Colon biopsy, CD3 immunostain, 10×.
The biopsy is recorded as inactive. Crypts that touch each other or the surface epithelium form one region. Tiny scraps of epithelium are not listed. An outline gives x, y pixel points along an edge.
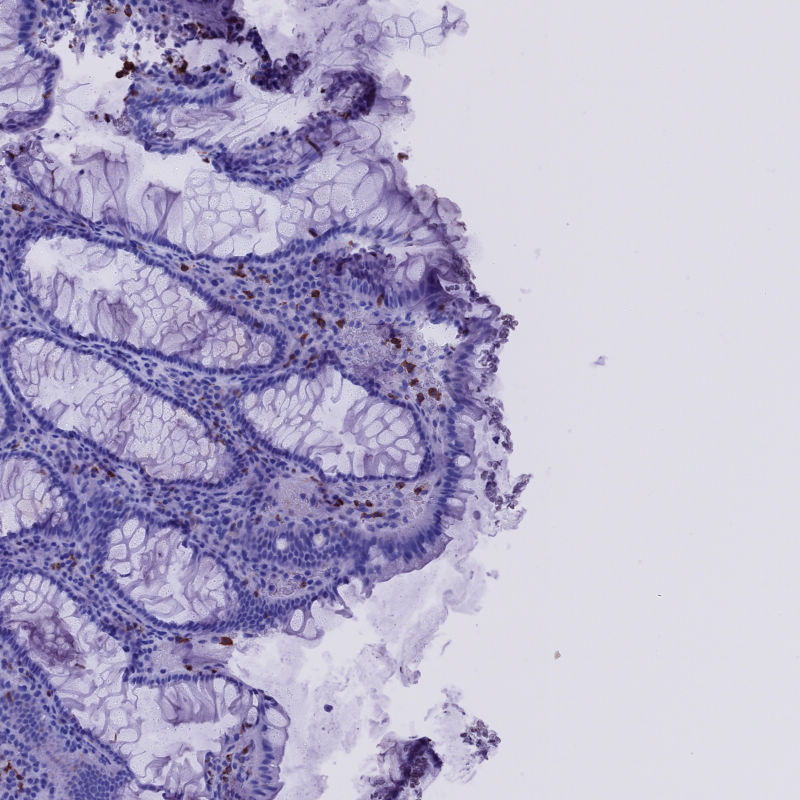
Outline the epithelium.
(370, 18) (343, 21) (350, 69) (321, 78) (325, 113) (290, 136) (254, 131) (247, 107) (255, 99) (240, 83) (198, 94) (131, 89) (111, 123) (116, 134) (165, 159) (194, 153) (204, 175) (189, 177) (182, 189) (142, 186) (126, 168) (103, 161) (68, 167) (34, 144) (9, 156) (14, 178) (68, 218) (217, 265) (275, 264) (345, 235) (398, 248) (398, 254) (342, 262) (339, 286) (380, 308) (408, 311) (469, 336) (444, 375) (442, 462) (431, 497) (411, 526) (379, 534) (335, 522) (246, 526) (239, 544) (262, 561) (311, 573) (346, 565) (323, 589) (291, 598) (260, 594) (199, 546) (178, 519) (163, 519) (103, 489) (85, 503) (39, 455) (0, 453) (0, 545) (35, 534) (87, 542) (94, 570) (109, 590) (157, 627) (245, 640) (284, 635) (312, 646) (330, 621) (350, 619) (378, 585) (437, 560) (465, 529) (478, 487) (479, 442) (492, 429) (484, 399) (495, 370) (494, 329) (449, 289) (462, 279) (459, 234) (444, 221) (441, 200) (409, 188) (382, 139) (378, 118) (389, 91) (381, 85) (392, 32)
(36, 0) (0, 0) (0, 133) (40, 127) (58, 102) (62, 64) (37, 40)
(180, 0) (198, 15) (214, 15) (230, 7) (235, 0)
(16, 235) (10, 262) (19, 291) (72, 340) (216, 377) (266, 372) (284, 359) (288, 336) (133, 242) (34, 221); excluding (35, 249) (40, 244) (46, 243) (52, 252) (62, 252) (70, 243) (76, 243) (78, 247) (70, 255) (72, 258) (82, 259) (87, 272) (106, 270) (115, 266) (121, 277) (114, 289) (85, 287) (79, 278) (59, 269) (50, 274) (35, 267)
(0, 378) (0, 442) (15, 435) (19, 424) (19, 413)
(1, 343) (7, 383) (45, 431) (81, 441) (161, 486) (219, 491) (247, 475) (244, 450) (195, 408) (107, 355) (28, 328)
(221, 396) (244, 435) (325, 483) (411, 484) (433, 470) (416, 409) (331, 352)
(0, 563) (1, 641) (113, 761) (67, 752) (34, 696) (4, 695) (10, 726) (57, 772) (65, 799) (216, 799) (212, 762) (249, 737) (256, 762) (239, 799) (277, 798) (293, 729) (279, 702) (226, 670) (145, 673) (134, 640) (69, 586); excluding (141, 748) (141, 742) (149, 718) (149, 713) (144, 708) (145, 704) (149, 704) (156, 709) (160, 723) (163, 726) (176, 728) (181, 725) (199, 724) (204, 727) (218, 724) (223, 725) (219, 735) (214, 740) (214, 745) (209, 749) (199, 749) (191, 752) (187, 748) (182, 747) (160, 754) (152, 753)
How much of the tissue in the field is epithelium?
About 60%.